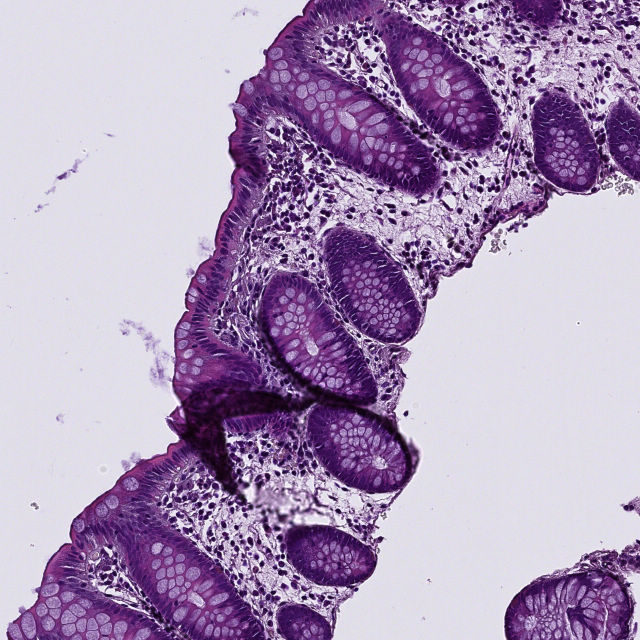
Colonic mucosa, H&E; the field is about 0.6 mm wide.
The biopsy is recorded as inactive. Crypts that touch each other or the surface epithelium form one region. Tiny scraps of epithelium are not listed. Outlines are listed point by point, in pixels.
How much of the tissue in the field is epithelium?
About 50%.
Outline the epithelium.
(382, 0) (311, 0) (265, 53) (264, 67) (241, 85) (233, 107) (235, 129) (229, 137) (234, 163) (231, 201) (219, 220) (212, 254) (190, 282) (185, 310) (174, 331) (172, 386) (180, 406) (167, 421) (178, 439) (164, 453) (139, 461) (73, 521) (69, 541) (44, 572) (36, 602) (9, 626) (7, 639) (176, 639) (142, 612) (106, 598) (91, 584) (89, 564) (103, 549) (122, 554) (135, 582) (166, 621) (187, 638) (266, 639) (261, 622) (222, 569) (166, 523) (163, 496) (194, 458) (221, 451) (227, 435) (266, 430) (284, 439) (293, 421) (292, 413) (286, 410) (248, 413) (244, 409) (247, 394) (259, 382) (260, 369) (223, 344) (213, 330) (244, 230) (267, 182) (267, 127) (271, 120) (289, 118) (347, 167) (405, 194) (420, 197) (439, 183) (440, 172) (429, 150) (396, 110) (313, 56) (322, 31) (365, 17)
(382, 16) (380, 35) (408, 105) (451, 145) (472, 152) (490, 148) (500, 130) (500, 112) (479, 74) (429, 30) (396, 12)
(508, 0) (525, 20) (540, 28) (553, 25) (563, 6) (562, 0)
(547, 92) (531, 116) (535, 163) (560, 188) (583, 193) (595, 184) (601, 166) (596, 145) (576, 103) (563, 93)
(620, 103) (606, 122) (608, 148) (620, 169) (639, 182) (639, 114)
(335, 228) (327, 238) (324, 257) (343, 310) (359, 331) (379, 342) (409, 340) (422, 315) (401, 268) (373, 237)
(276, 275) (259, 304) (259, 329) (277, 365) (317, 400) (308, 419) (317, 458) (339, 481) (364, 493) (402, 490) (415, 472) (414, 459) (394, 423) (372, 410) (378, 387) (362, 351) (312, 283) (288, 272)
(277, 616) (279, 630) (285, 639) (332, 639) (332, 627) (326, 618) (304, 605) (284, 607)
(287, 533) (285, 548) (289, 561) (301, 575) (318, 585) (346, 588) (367, 580) (374, 572) (377, 561) (370, 548) (342, 530) (327, 525) (300, 525)
(633, 601) (622, 579) (603, 570) (542, 578) (514, 598) (504, 631) (507, 639) (626, 639)